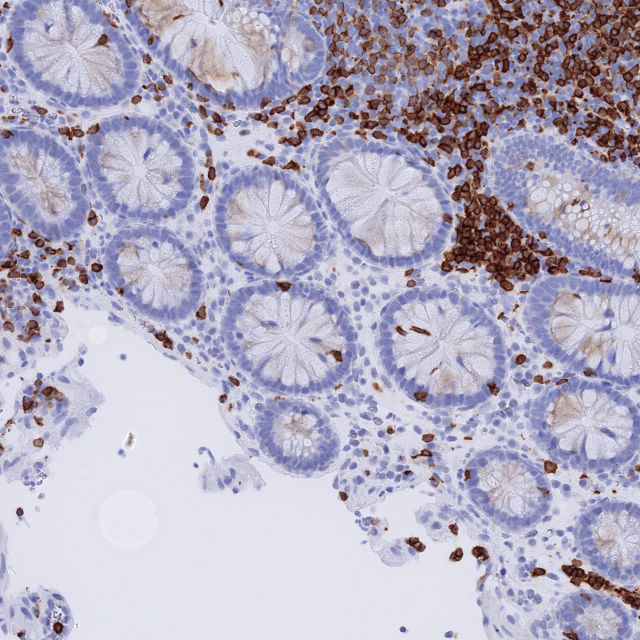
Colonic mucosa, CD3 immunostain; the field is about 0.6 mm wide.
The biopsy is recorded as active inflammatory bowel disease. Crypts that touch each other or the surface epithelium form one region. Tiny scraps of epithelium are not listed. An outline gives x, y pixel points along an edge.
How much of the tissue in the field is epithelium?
About 45%.
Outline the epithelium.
12,14 11,57 36,89 73,108 94,110 118,105 133,94 140,65 125,36 93,0 26,0
96,126 88,138 87,165 110,212 153,222 182,214 196,188 196,170 177,134 138,115 116,116
118,0 161,64 228,111 264,109 293,95 326,59 310,22 275,0
0,196 0,253 12,238 10,209
5,130 0,134 0,183 7,198 37,232 53,240 71,237 84,226 90,209 75,159 47,135
117,233 105,253 108,281 117,293 161,323 190,316 207,290 207,278 184,241 164,227
254,166 222,186 213,224 223,253 243,270 268,279 232,296 219,333 237,364 266,390 321,394 354,363 357,333 346,308 326,289 292,277 317,267 333,236 295,178; excluding 255,350 256,347 261,343 261,337 263,335 301,335 303,337 303,346 310,356 317,358 321,364 321,370 318,371 311,360 306,361 296,352 293,355 294,376 290,380 286,377 285,374 287,365 283,359 283,357 287,354 287,351 285,349 278,351 275,345 269,345 267,349 261,354 257,354; excluding 274,193 277,193 279,198 278,211 274,215 268,215 267,219 269,221 275,222 285,220 286,225 292,230 287,239 281,243 278,242 276,237 270,237 265,228 259,230 257,229 257,226 254,221 256,215 248,207 249,204 258,202 261,203 265,209 268,210 270,208 272,195
320,148 315,184 337,231 357,254 381,268 402,269 444,249 454,223 452,204 418,157 363,136 340,136; excluding 406,208 409,211 409,215 406,219 409,230 403,235 395,232 389,236 387,234 387,226 395,218 395,209 398,207
519,135 492,159 498,198 569,257 630,279 552,275 532,289 522,311 528,333 558,362 598,380 566,381 536,400 531,434 572,469 614,469 639,449 639,411 607,383 639,385 639,178 550,136; excluding 620,328 630,329 637,336 635,340 630,341 627,344 627,348 631,355 631,361 626,371 623,369 619,362 620,346 618,343 617,334
398,295 382,311 376,347 385,372 406,395 433,409 474,408 496,396 507,376 505,331 453,289 428,286
260,410 255,425 260,446 287,471 298,475 323,472 338,457 339,435 318,409 297,401 272,400
481,451 465,470 472,502 509,532 523,532 536,525 553,500 545,474 516,452 495,448
603,501 580,517 574,529 578,547 589,564 604,576 617,582 637,581 639,505 629,501
555,611 556,624 566,639 632,637 631,616 603,593 572,593